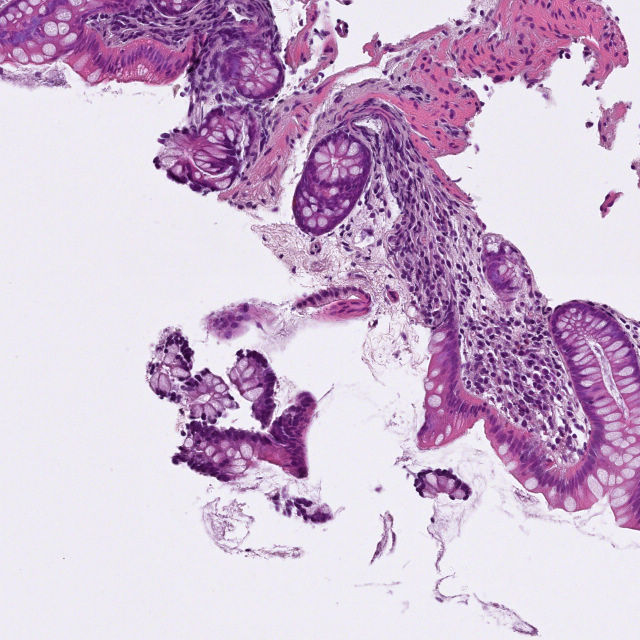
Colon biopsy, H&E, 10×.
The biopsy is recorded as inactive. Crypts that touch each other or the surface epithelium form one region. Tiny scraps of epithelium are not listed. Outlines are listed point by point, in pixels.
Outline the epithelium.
(0, 11) (0, 66) (63, 62) (90, 86) (168, 84) (196, 70) (206, 40) (195, 35) (182, 51) (149, 40) (111, 46) (85, 23) (89, 15) (126, 12) (137, 0) (13, 0)
(151, 0) (160, 12) (174, 18) (191, 11) (203, 0)
(256, 116) (244, 105) (213, 109) (197, 124) (163, 133) (157, 140) (162, 148) (152, 163) (169, 180) (196, 193) (223, 192) (257, 161) (260, 129)
(246, 32) (225, 53) (220, 66) (221, 79) (243, 98) (262, 102) (283, 87) (285, 68) (261, 32)
(344, 129) (315, 144) (292, 200) (296, 224) (316, 237) (332, 231) (353, 211) (369, 181) (373, 165) (369, 148)
(497, 235) (489, 237) (484, 243) (482, 261) (488, 282) (505, 302) (512, 299) (528, 281) (528, 266) (522, 253)
(170, 336) (151, 383) (157, 394) (175, 403) (185, 402) (189, 409) (180, 459) (196, 472) (227, 484) (244, 478) (261, 462) (299, 480) (309, 472) (307, 433) (317, 408) (314, 397) (301, 393) (272, 421) (277, 378) (264, 355) (255, 350) (238, 354) (227, 373) (227, 383) (208, 369) (192, 374) (194, 355) (187, 341); excluding (232, 386) (236, 388) (241, 396) (251, 402) (251, 415) (261, 425) (259, 431) (234, 427) (217, 427) (218, 419) (226, 416) (227, 409) (233, 410) (239, 408) (238, 403) (230, 393) (230, 388)
(277, 316) (262, 305) (242, 303) (221, 312) (210, 312) (203, 318) (202, 324) (208, 335) (228, 341) (244, 334) (251, 324) (258, 329) (273, 324)
(296, 305) (299, 309) (316, 308) (318, 321) (327, 323) (368, 314) (371, 311) (372, 299) (360, 287) (332, 285) (306, 295)
(407, 303) (430, 335) (424, 421) (417, 433) (421, 448) (452, 443) (482, 420) (494, 452) (527, 491) (569, 513) (606, 497) (618, 524) (639, 531) (639, 355) (611, 314) (576, 299) (557, 307) (549, 321) (591, 427) (582, 459) (562, 465) (538, 437) (463, 386) (459, 322) (447, 292) (429, 286)
(415, 476) (415, 489) (425, 498) (435, 499) (439, 494) (446, 494) (451, 500) (463, 501) (469, 498) (472, 492) (465, 482) (452, 471) (444, 468) (428, 468)
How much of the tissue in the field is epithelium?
About 40%.